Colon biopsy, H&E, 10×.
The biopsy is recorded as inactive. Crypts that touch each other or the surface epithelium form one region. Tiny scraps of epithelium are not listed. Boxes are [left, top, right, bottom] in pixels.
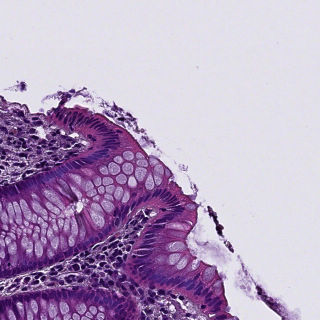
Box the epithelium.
[0, 104, 237, 319]
[0, 287, 138, 319]
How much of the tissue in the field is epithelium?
About 60%.